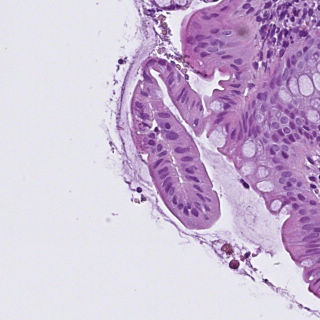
Colonic mucosa, H&E; the field is about 0.3 mm wide.
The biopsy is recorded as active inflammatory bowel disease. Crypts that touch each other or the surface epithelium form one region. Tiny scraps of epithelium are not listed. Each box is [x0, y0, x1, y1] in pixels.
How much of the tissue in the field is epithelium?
About 60%.
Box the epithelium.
[130, 0, 319, 298]
[147, 0, 194, 12]